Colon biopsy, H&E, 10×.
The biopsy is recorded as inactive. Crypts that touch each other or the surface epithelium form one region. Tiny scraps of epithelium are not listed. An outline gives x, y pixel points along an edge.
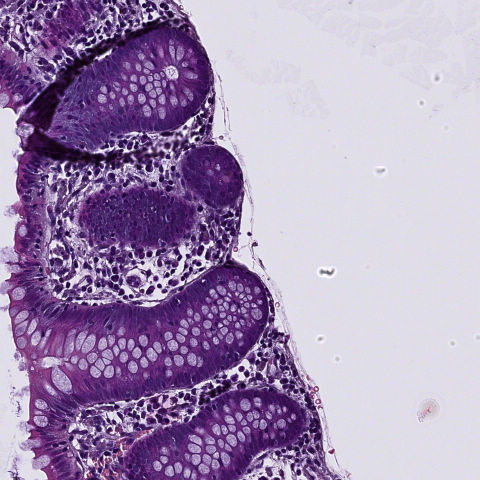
Epithelium makes up about 60% of the tissue, in 5 regions, 3 cut by the border.
Epithelium:
(179, 27) (160, 23) (139, 30) (61, 91) (44, 89) (33, 71) (0, 45) (0, 105) (18, 115) (26, 142) (18, 160) (15, 256) (6, 265) (13, 339) (29, 379) (27, 445) (46, 479) (83, 479) (70, 441) (70, 427) (82, 408) (208, 380) (243, 359) (270, 317) (265, 284) (235, 263) (216, 266) (150, 307) (80, 306) (56, 298) (48, 288) (43, 255) (50, 167) (126, 133) (174, 130) (204, 104) (214, 82) (201, 43)
(88, 1) (75, 0) (62, 7) (50, 25) (50, 32) (55, 39) (65, 40) (81, 30) (92, 13) (92, 7)
(78, 217) (80, 227) (95, 239) (150, 248) (179, 243) (196, 221) (187, 203) (146, 187) (102, 190) (85, 201)
(195, 149) (181, 164) (187, 186) (209, 205) (223, 208) (235, 203) (244, 189) (238, 163) (219, 146)
(305, 412) (275, 389) (227, 393) (191, 420) (137, 442) (121, 471) (125, 479) (239, 479) (261, 452) (299, 437)